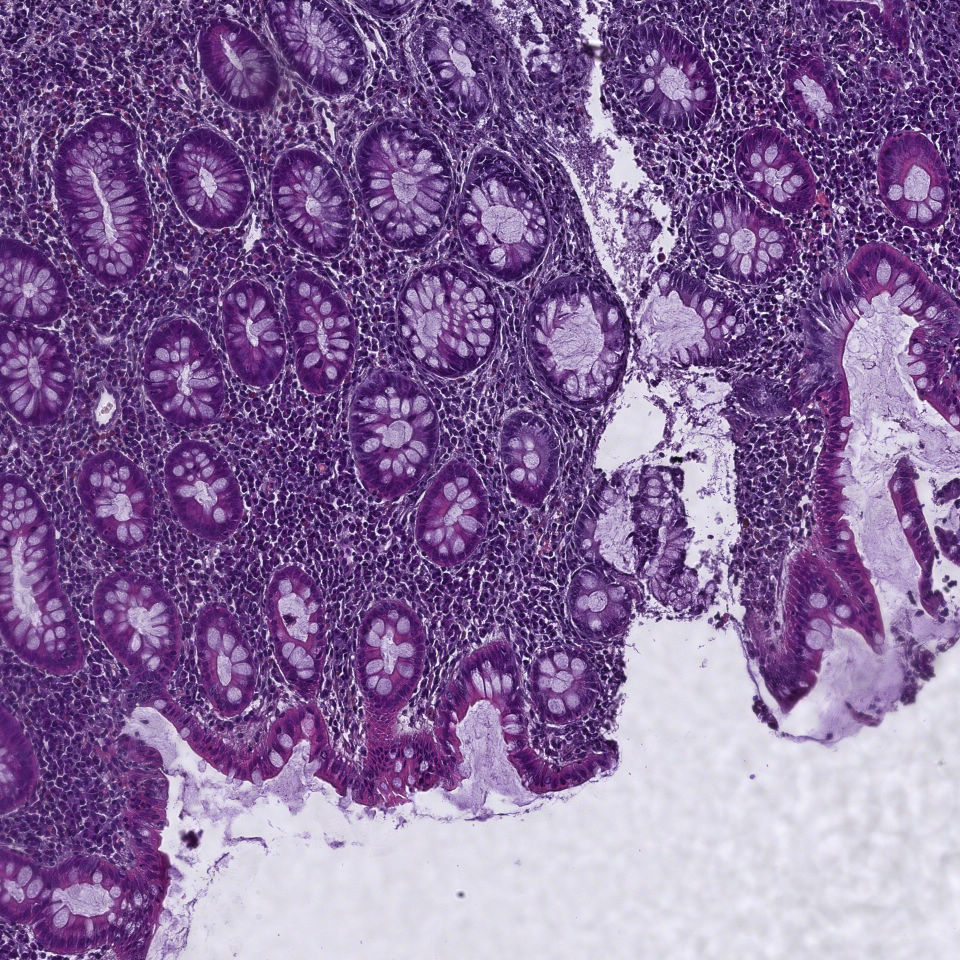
Colon biopsy, H&E, 10×.
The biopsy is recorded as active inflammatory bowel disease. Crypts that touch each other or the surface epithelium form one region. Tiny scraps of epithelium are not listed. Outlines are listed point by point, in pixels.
Epithelium:
104,115 62,143 53,171 66,232 80,263 94,278 118,286 144,267 154,222 135,132
214,18 198,43 207,80 230,106 266,112 281,84 272,52 247,28 227,18
268,3 267,23 277,46 304,82 331,97 352,91 369,61 358,32 322,0
351,0 370,13 387,19 406,13 422,0
384,121 362,139 356,152 363,205 387,244 420,250 444,226 455,187 442,148 421,127
430,21 419,36 420,56 447,100 477,119 492,104 494,76 459,21
635,27 618,54 621,80 632,101 647,118 674,131 703,127 717,101 708,62 671,27
767,127 746,135 735,156 739,177 758,199 724,190 704,198 691,214 690,235 705,260 727,279 747,286 781,275 796,253 782,220 759,202 797,215 816,198 808,164 787,138
793,60 784,73 786,102 803,123 823,133 836,132 845,116 834,77 817,59
786,0 803,24 823,26 861,10 868,12 896,44 904,42 909,33 909,20 902,0
0,237 0,397 19,421 41,426 66,410 75,385 64,345 38,328 65,313 68,292 43,254
197,129 185,136 170,156 168,181 181,209 193,221 206,228 226,228 245,212 251,183 230,142 209,129
295,149 282,157 272,177 275,211 303,249 322,258 338,254 353,230 349,194 324,157
484,149 466,173 455,224 484,271 515,281 541,262 555,224 541,195 515,163 502,153; excluding 486,209 501,206 516,211 523,220 523,232 521,236 517,239 507,241 498,233 491,230 485,223
882,244 864,249 840,274 828,278 804,308 808,341 790,373 746,379 720,410 734,440 752,420 798,410 825,420 813,486 819,551 814,555 804,549 788,566 784,643 759,660 764,682 784,710 814,688 823,658 834,648 835,630 854,630 878,657 886,654 882,611 871,573 858,552 845,494 853,469 855,424 844,353 864,313 863,304 886,296 915,321 906,347 909,376 919,398 959,432 959,390 944,373 945,352 959,330 959,311 915,265
908,133 892,139 881,150 880,196 901,222 927,230 947,218 951,183 936,148 925,137
174,320 156,330 146,347 145,389 169,421 187,428 203,427 221,413 226,394 223,368 196,325
242,281 223,297 225,342 238,375 251,385 267,387 286,360 286,330 271,294 256,282
299,271 285,286 289,332 297,348 296,370 309,390 331,391 350,370 358,330 332,285 312,273
382,371 355,393 350,437 363,482 389,499 410,490 429,468 440,422 426,390
442,263 418,271 404,286 393,330 395,340 417,367 452,378 471,372 494,355 501,339 502,307 471,272
571,274 537,295 527,313 525,337 532,367 546,388 566,404 587,410 606,403 621,386 632,324 617,295 591,278; excluding 588,307 600,330 602,347 588,370 562,368 553,350 555,335 571,319 578,317 581,309
645,284 646,294 656,292 664,299 676,297 702,322 699,340 674,344 657,355 656,360 663,367 676,370 723,367 746,356 755,344 756,330 744,311 690,273 663,265
6,474 0,477 0,632 23,659 67,673 84,654 77,613 58,579 53,522 34,488
109,451 85,464 78,491 99,536 111,546 131,552 152,540 155,500 143,472 122,454
186,441 170,454 165,466 166,486 177,516 201,537 225,538 236,529 244,509 238,483 215,449 204,442
462,462 450,463 436,477 417,515 418,544 441,565 467,559 487,528 487,494 474,470
518,412 505,423 500,455 513,495 521,502 535,505 555,482 560,444 544,420 530,412
678,468 645,466 637,476 631,512 634,574 619,570 604,556 601,521 627,495 624,477 615,473 604,479 587,498 573,529 577,570 568,595 568,613 586,637 599,641 625,631 634,603 645,600 648,592 664,606 679,610 703,600 703,592 688,576 691,530 679,495 684,478
897,455 887,487 895,509 895,519 920,568 918,590 921,602 929,613 936,615 945,603 941,593 934,591 933,574 937,551 919,499 918,476 914,464 908,457
955,479 936,494 936,497 943,504 954,500 955,506 959,509 959,480
96,591 95,622 106,644 133,676 132,684 123,689 125,708 129,712 154,709 196,754 235,781 259,784 271,780 300,756 341,797 364,806 393,806 417,792 451,791 469,772 464,766 459,724 478,703 494,707 507,758 523,786 533,793 579,787 609,769 617,757 611,748 559,765 546,761 532,748 522,674 513,649 503,640 489,643 462,663 443,694 432,732 402,731 399,714 421,677 426,635 410,608 395,600 376,605 359,630 355,668 367,703 366,750 357,760 345,757 331,745 315,703 329,649 325,600 316,582 293,566 274,576 263,612 278,663 304,702 286,712 258,747 237,748 188,713 169,689 181,628 177,608 162,586 127,570 111,575
209,608 201,614 195,636 202,690 219,712 231,715 252,701 259,666 234,617 222,608
937,529 936,534 944,555 959,566 959,529 957,534
140,739 126,745 130,868 85,855 46,868 0,850 0,916 27,925 47,949 73,955 109,945 116,959 147,959 171,881 161,849 170,784 160,752
0,706 0,813 30,796 38,771 33,750 22,729
571,646 558,646 539,655 530,674 533,705 542,717 558,724 585,713 602,687 592,654
Epithelium makes up about 45% of the tissue, in 37 regions, 10 cut by the border.